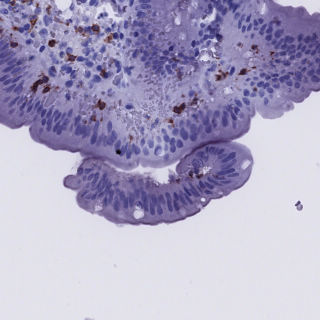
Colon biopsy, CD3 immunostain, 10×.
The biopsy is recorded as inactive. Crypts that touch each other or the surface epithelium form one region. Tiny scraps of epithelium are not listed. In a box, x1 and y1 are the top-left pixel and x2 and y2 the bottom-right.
Epithelium:
x1=0 y1=0 x2=319 y2=228
Epithelium makes up about 75% of the tissue, in 1 region, 1 cut by the border.